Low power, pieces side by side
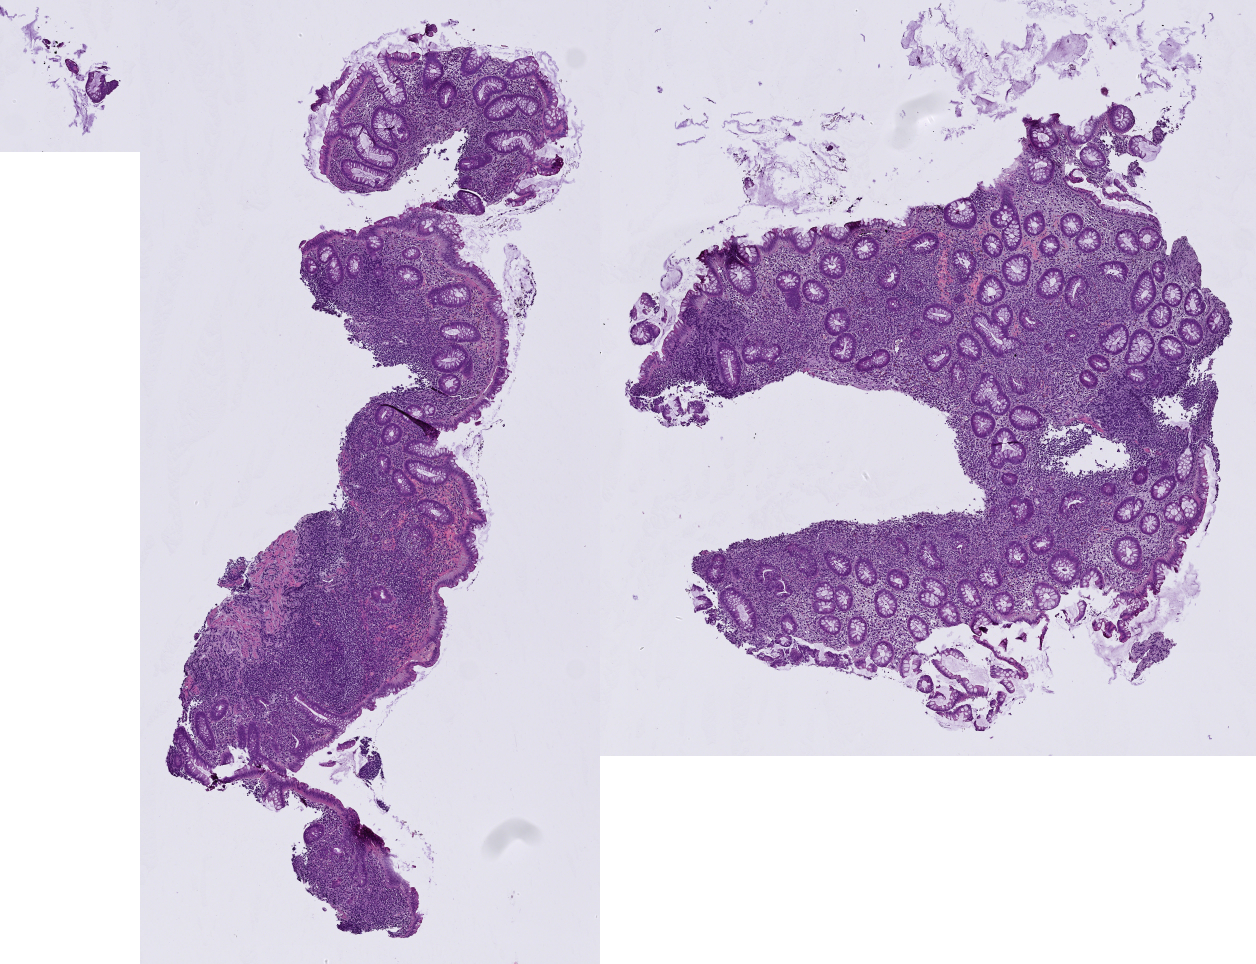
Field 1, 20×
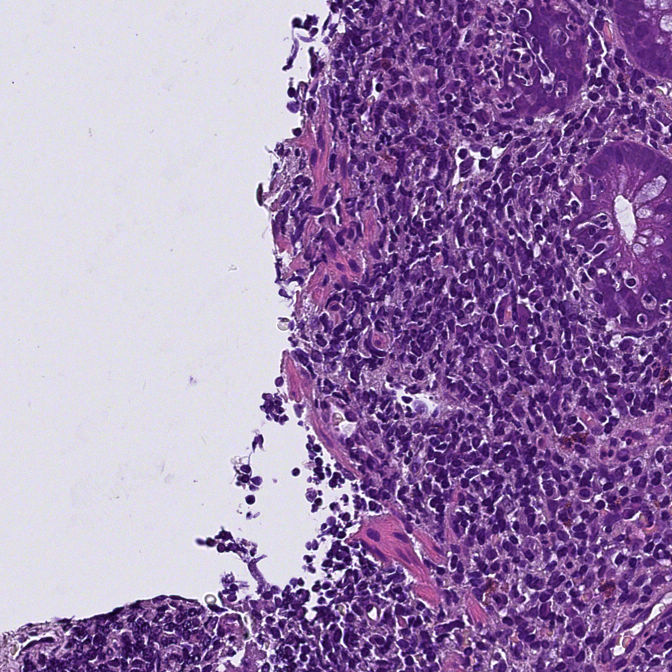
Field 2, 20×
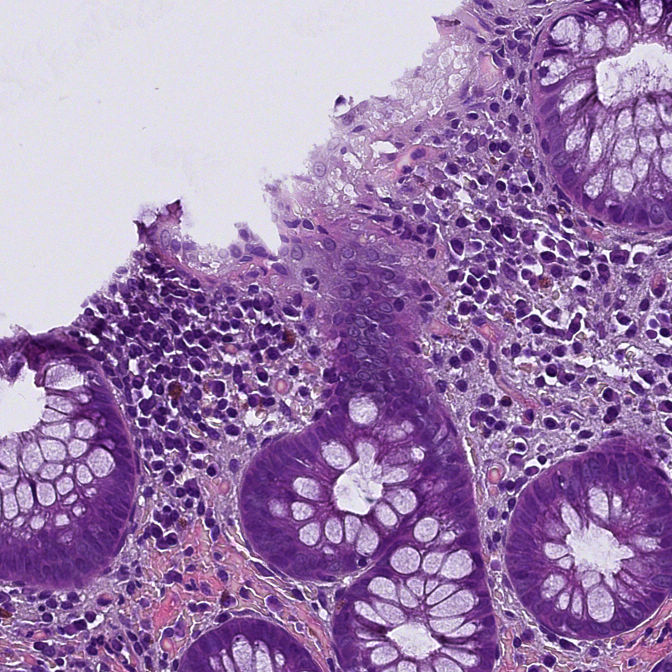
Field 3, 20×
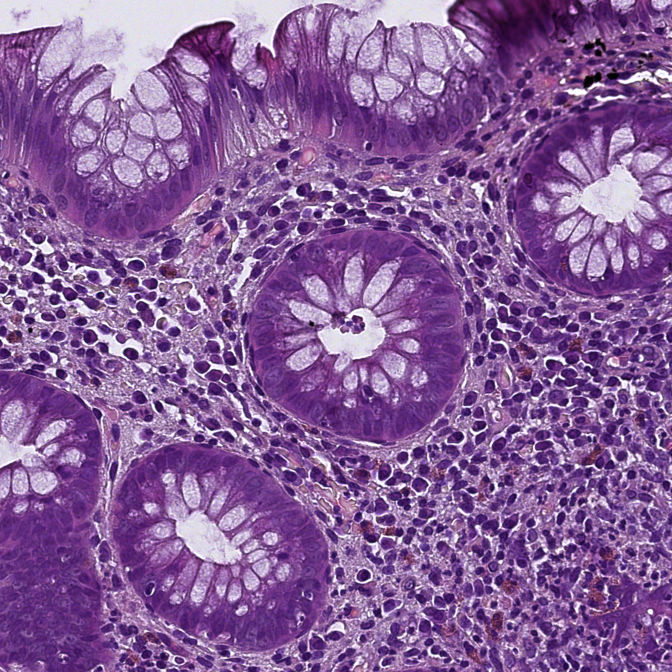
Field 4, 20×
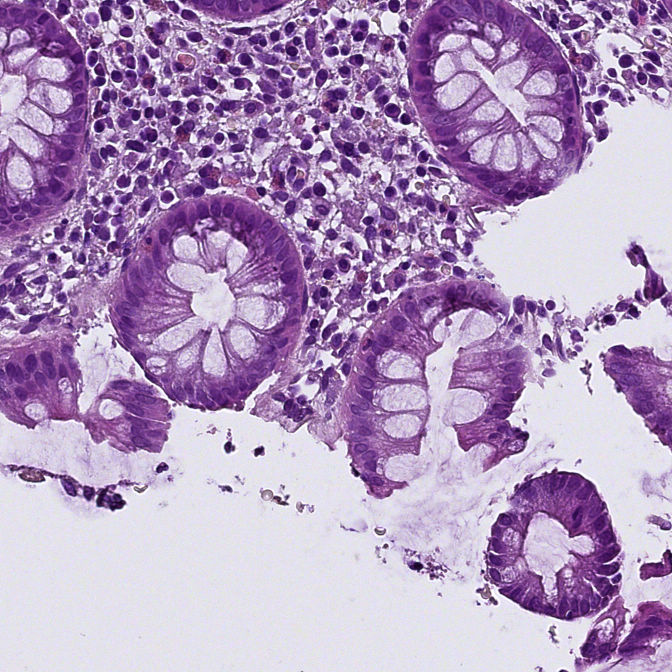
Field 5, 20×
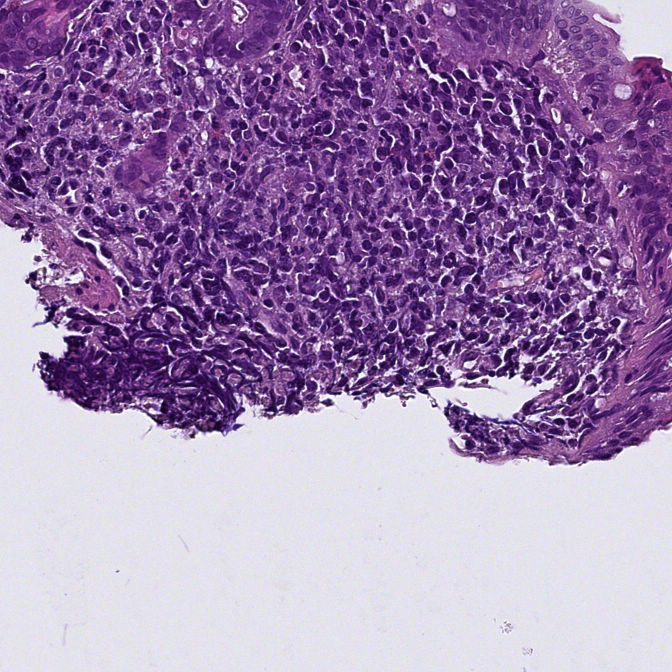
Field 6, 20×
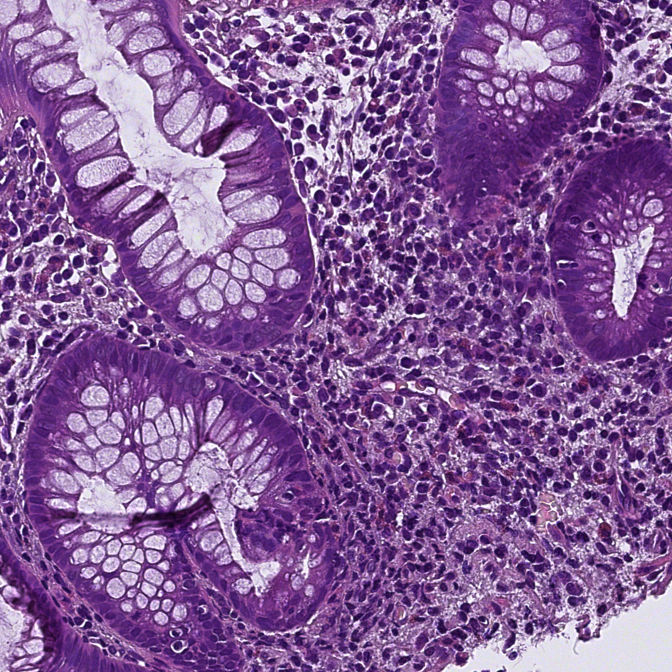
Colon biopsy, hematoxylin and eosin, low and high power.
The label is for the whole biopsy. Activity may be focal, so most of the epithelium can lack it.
Colonic mucosa with active inflammation (intraepithelial neutrophils), in inflammatory bowel disease.